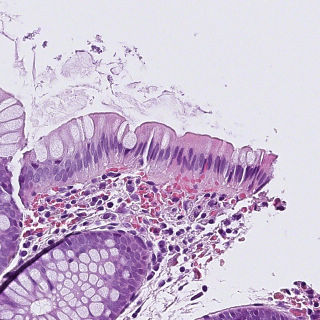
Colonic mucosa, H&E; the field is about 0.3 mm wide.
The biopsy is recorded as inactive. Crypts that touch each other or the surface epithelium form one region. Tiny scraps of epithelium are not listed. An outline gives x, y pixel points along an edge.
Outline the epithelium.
0,86 0,275 13,260 20,245 22,213 13,196 11,168 13,159 0,153 6,135 1,130 5,124 2,119 6,111 3,104 12,100 13,96
17,196 26,205 40,193 86,180 105,165 132,166 189,184 209,181 255,194 272,179 273,159 209,135 189,131 179,135 160,122 145,122 131,130 121,115 97,112 90,116 90,136 83,132 76,139 68,122 44,139 44,159 33,149 23,155
149,247 127,231 85,231 52,242 0,286 0,319 117,319 142,285
197,319 296,319 268,307 237,307
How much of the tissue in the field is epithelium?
About 50%.